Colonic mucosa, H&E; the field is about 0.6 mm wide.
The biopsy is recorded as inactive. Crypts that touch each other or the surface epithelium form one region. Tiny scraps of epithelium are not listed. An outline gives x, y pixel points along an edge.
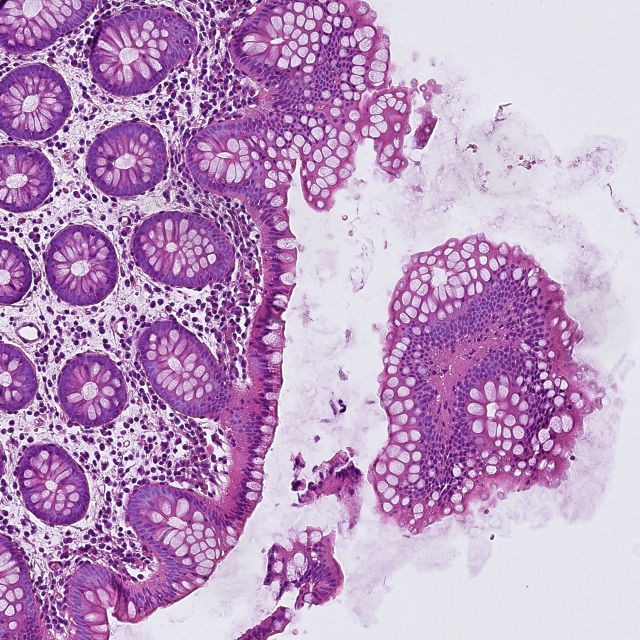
Epithelium makes up about 60% of the tissue, in 17 regions, 8 cut by the border.
Epithelium:
(43, 64) (18, 68) (0, 82) (0, 128) (23, 141) (39, 141) (55, 134) (73, 105) (66, 80)
(0, 46) (14, 55) (41, 51) (83, 23) (99, 0) (0, 0)
(363, 0) (261, 0) (232, 37) (236, 64) (259, 86) (264, 104) (203, 128) (189, 143) (186, 162) (198, 184) (238, 199) (261, 231) (262, 303) (247, 344) (251, 382) (240, 389) (210, 349) (171, 320) (152, 324) (136, 344) (152, 387) (173, 410) (214, 420) (230, 432) (228, 485) (218, 500) (166, 483) (135, 488) (124, 517) (156, 558) (157, 570) (133, 584) (101, 564) (84, 564) (67, 586) (64, 639) (109, 639) (109, 615) (135, 623) (202, 587) (262, 499) (284, 381) (282, 314) (297, 276) (299, 246) (287, 207) (297, 161) (305, 198) (320, 212) (333, 206) (366, 139) (388, 174) (399, 174) (409, 162) (403, 149) (411, 99) (390, 80) (391, 60) (379, 57) (385, 38) (377, 14)
(139, 121) (124, 121) (107, 129) (89, 148) (86, 171) (94, 185) (109, 196) (128, 200) (144, 194) (162, 180) (168, 168) (162, 135)
(189, 21) (174, 11) (129, 7) (101, 22) (89, 42) (94, 79) (121, 98) (151, 91) (192, 55) (198, 36)
(0, 240) (0, 305) (11, 305) (19, 302) (28, 292) (33, 281) (33, 272) (28, 256) (21, 247) (11, 241)
(0, 147) (0, 208) (17, 213) (37, 210) (51, 194) (55, 183) (51, 163) (35, 149) (21, 145)
(88, 224) (62, 230) (50, 242) (44, 256) (45, 274) (51, 289) (75, 307) (104, 300) (115, 288) (119, 277) (115, 247) (103, 232)
(134, 232) (131, 252) (157, 282) (195, 290) (220, 281) (233, 270) (235, 252) (227, 236) (213, 221) (194, 212) (162, 211)
(481, 232) (411, 254) (389, 293) (388, 440) (368, 480) (382, 516) (411, 531) (495, 491) (555, 487) (601, 400) (559, 284)
(0, 343) (0, 410) (12, 414) (33, 401) (39, 381) (34, 366) (19, 348)
(82, 353) (62, 369) (58, 399) (72, 421) (95, 428) (117, 418) (125, 409) (129, 394) (122, 372) (110, 358)
(32, 446) (15, 472) (26, 508) (53, 527) (80, 521) (91, 499) (85, 474) (60, 446) (53, 443)
(362, 474) (352, 465) (338, 472) (337, 469) (348, 460) (341, 454) (338, 454) (329, 462) (329, 468) (326, 473) (320, 476) (317, 483) (311, 483) (308, 486) (307, 492) (299, 499) (299, 501) (304, 504) (323, 495) (336, 495) (340, 497) (343, 494) (353, 497) (361, 482)
(0, 533) (0, 639) (58, 639) (42, 624) (23, 550)
(293, 613) (290, 609) (282, 606) (237, 639) (267, 639) (273, 635) (282, 633) (292, 621)
(315, 527) (308, 527) (301, 535) (291, 538) (287, 546) (275, 544) (268, 553) (267, 582) (278, 584) (280, 596) (297, 589) (295, 605) (298, 608) (305, 604) (319, 606) (338, 593) (344, 579) (334, 557) (334, 537)